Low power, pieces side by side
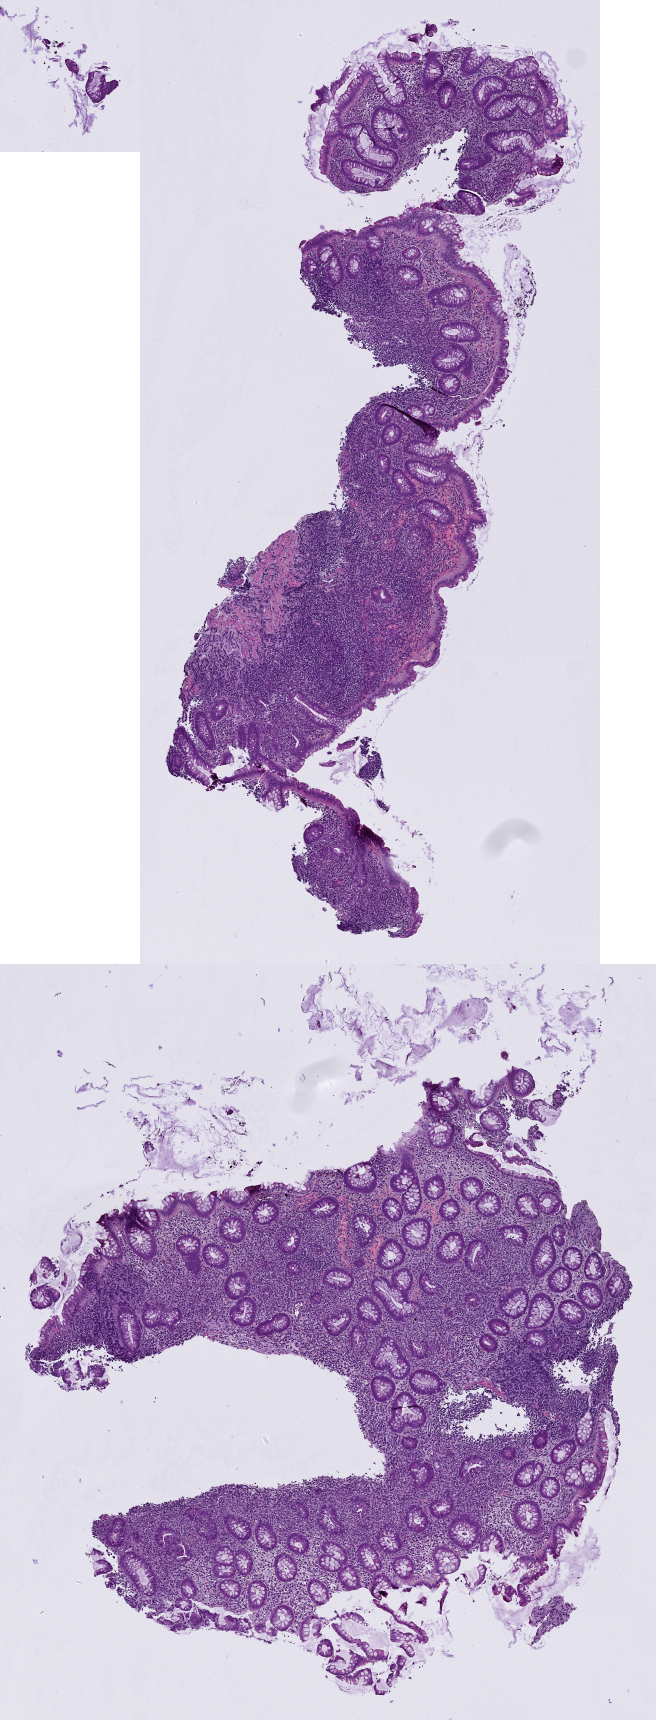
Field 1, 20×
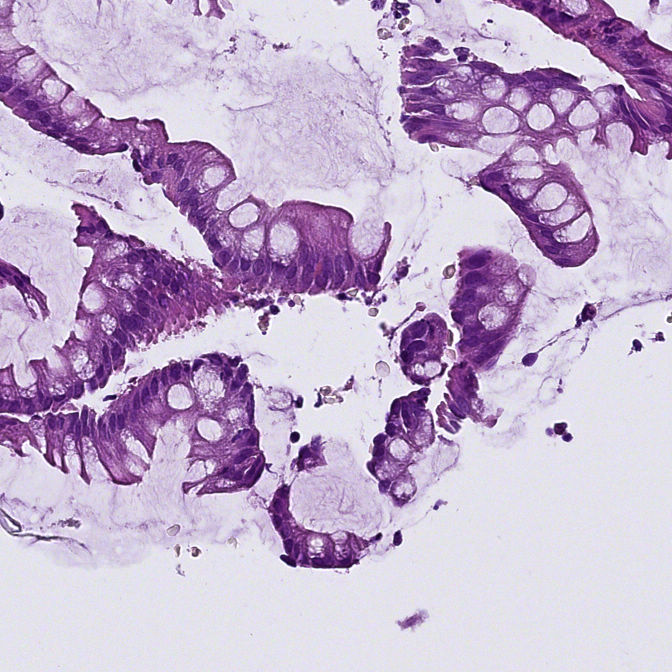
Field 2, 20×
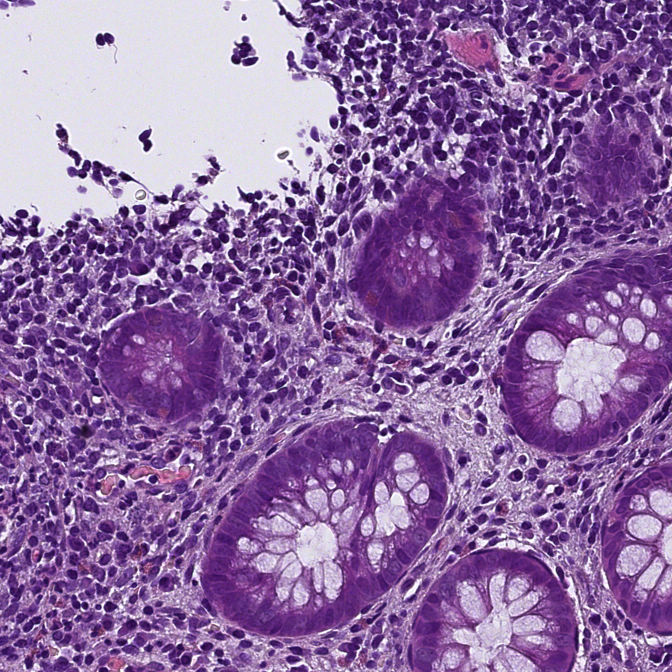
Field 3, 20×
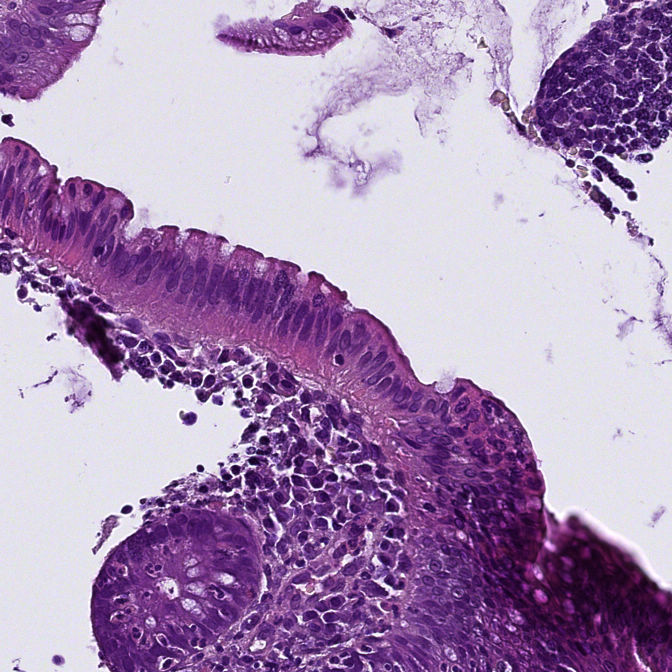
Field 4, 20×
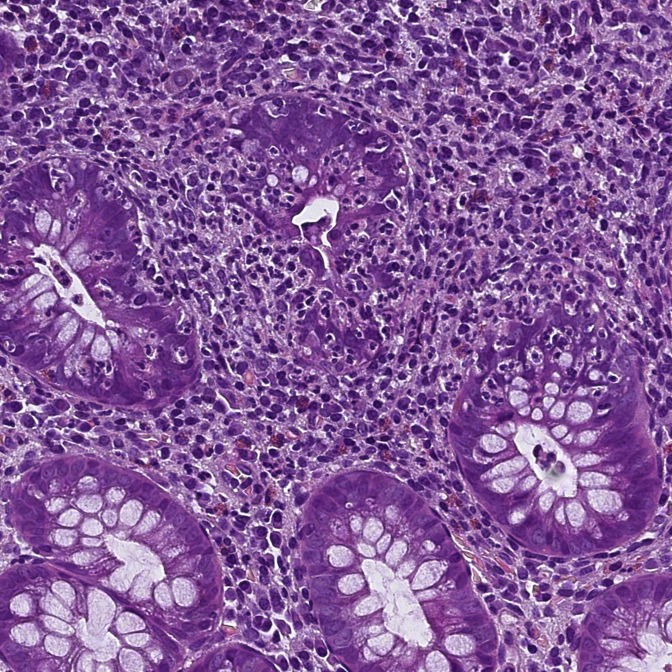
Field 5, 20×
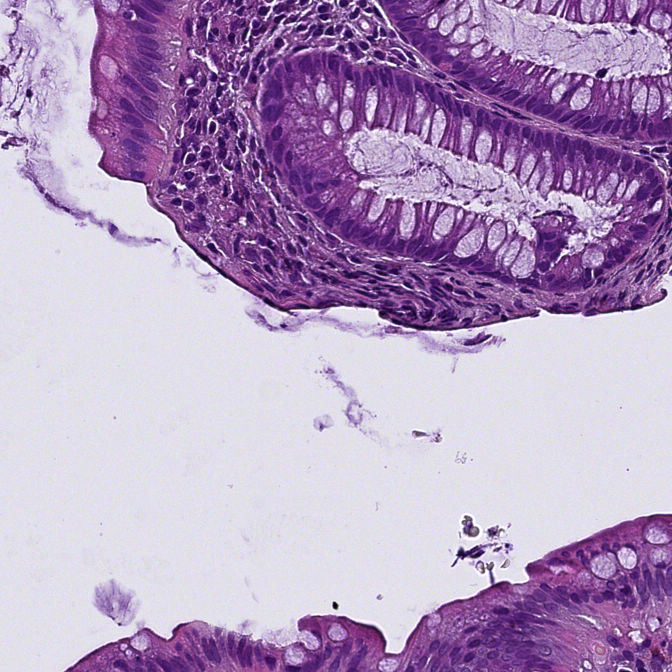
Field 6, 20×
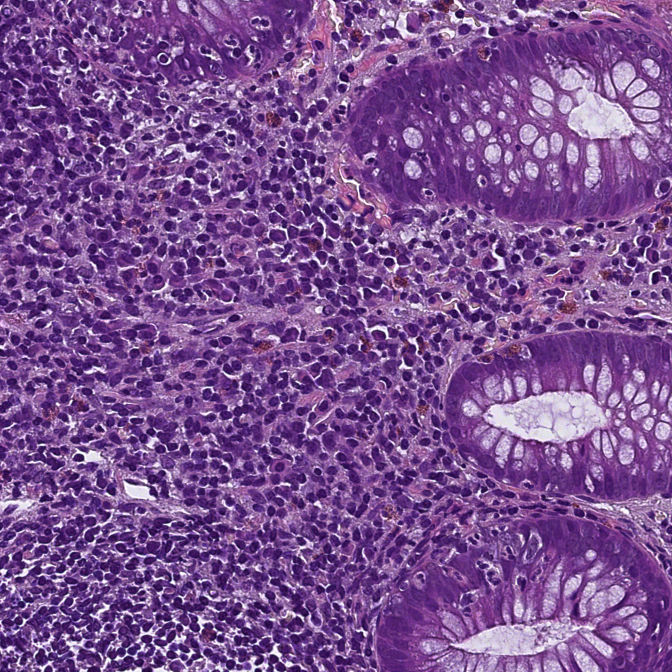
Endoscopic colon biopsy, H&E.
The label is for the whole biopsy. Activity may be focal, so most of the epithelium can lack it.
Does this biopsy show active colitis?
Colonic mucosa with active inflammation (intraepithelial neutrophils), in inflammatory bowel disease.